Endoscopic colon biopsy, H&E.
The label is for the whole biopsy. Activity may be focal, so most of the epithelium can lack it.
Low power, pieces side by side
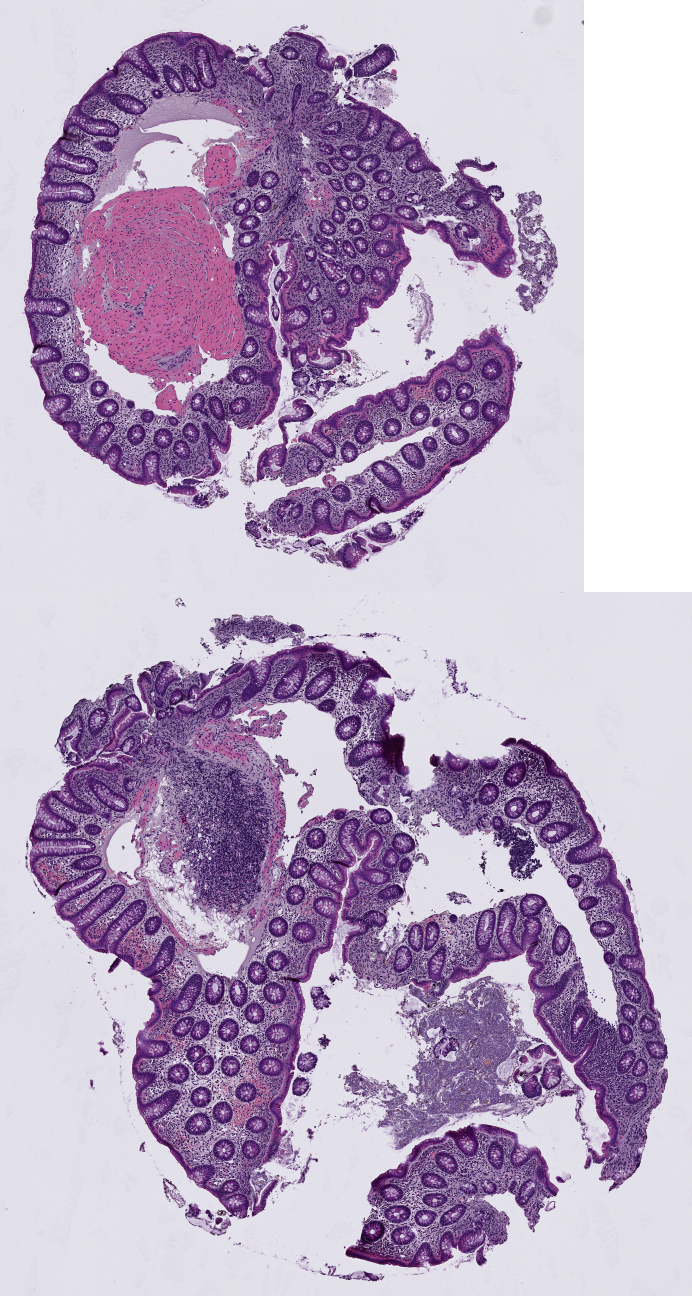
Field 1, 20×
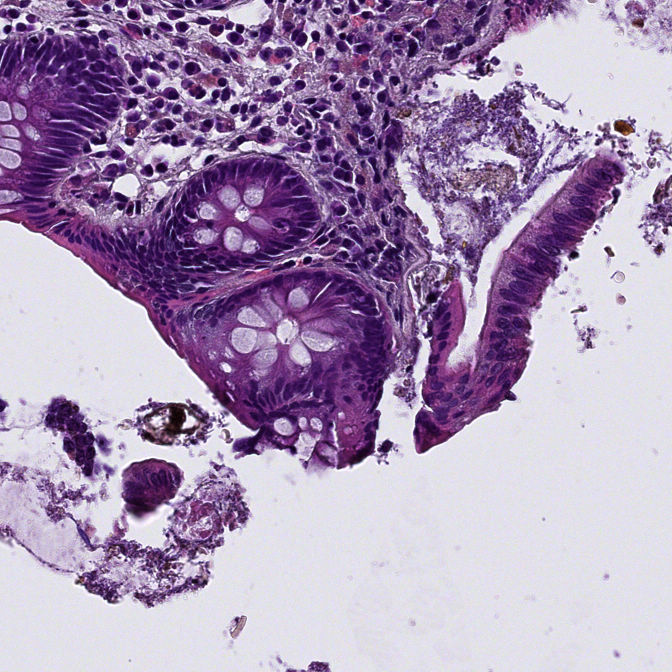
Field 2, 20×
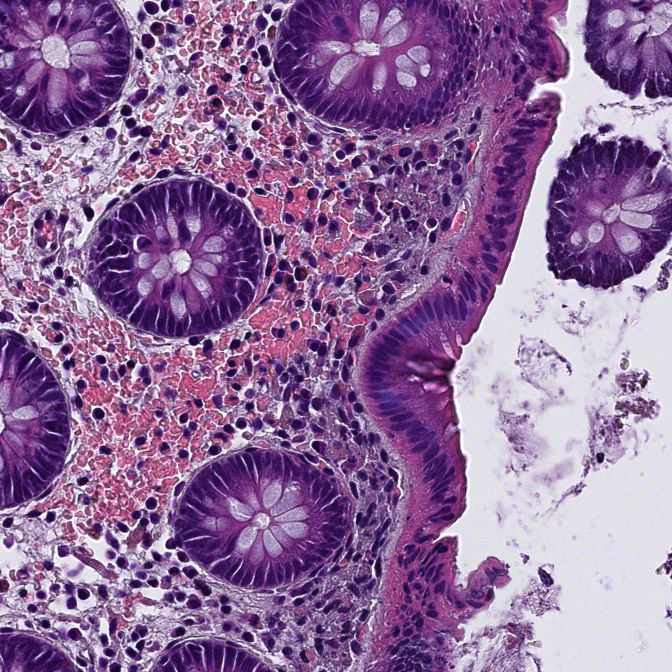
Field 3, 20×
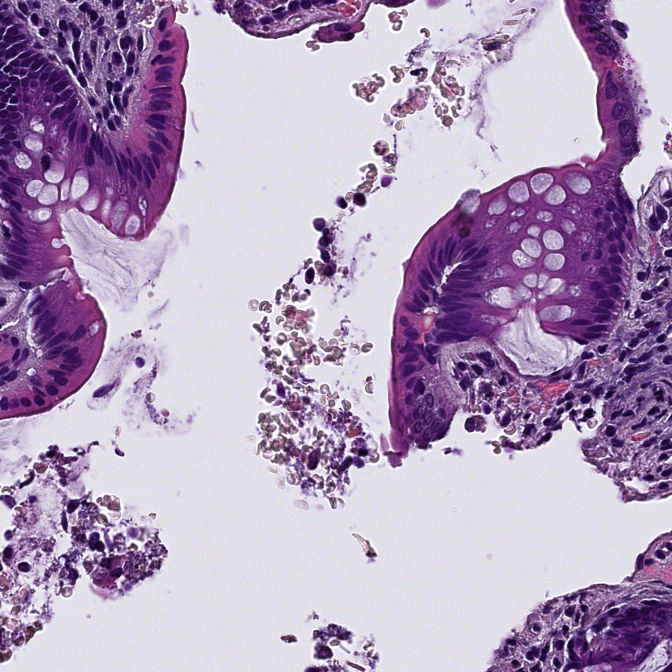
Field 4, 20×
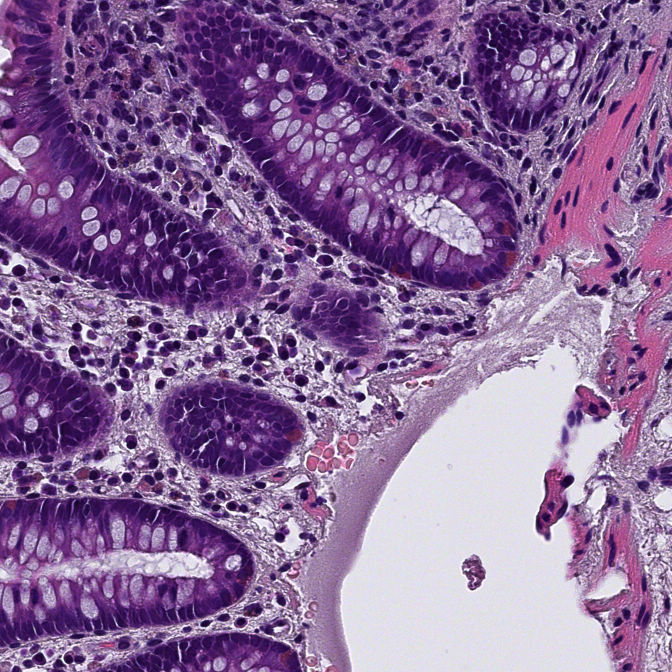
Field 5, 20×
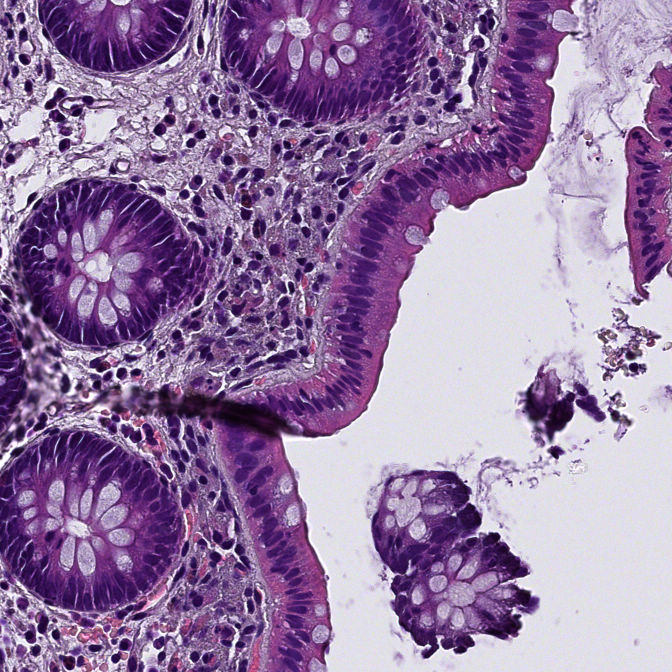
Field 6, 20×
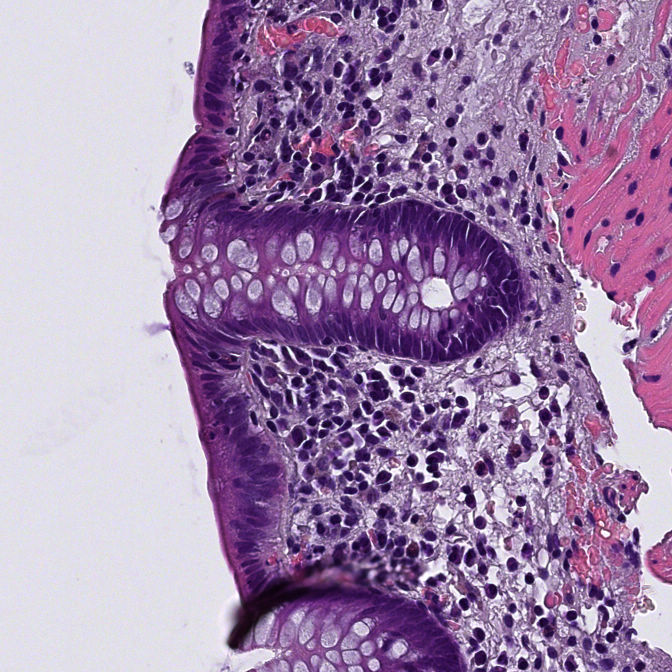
Inactive: the epithelium is free of neutrophils.